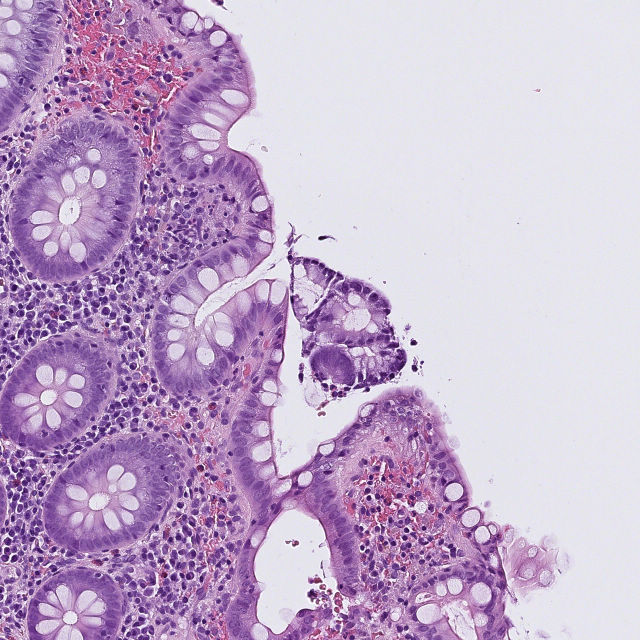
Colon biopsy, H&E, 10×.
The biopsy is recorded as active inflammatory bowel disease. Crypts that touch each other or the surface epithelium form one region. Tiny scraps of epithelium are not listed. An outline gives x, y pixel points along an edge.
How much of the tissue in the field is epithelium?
About 50%.
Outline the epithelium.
61,0 0,0 0,56 12,61 10,68 0,66 0,135 47,77
104,117 62,121 12,197 13,240 44,280 84,275 126,236 138,199 140,153 129,134; excluding 86,170 89,173 87,182 89,190 82,200 79,217 73,224 75,232 68,235 68,241 65,243 63,235 58,232 61,225 60,209 71,196 65,188 65,179 73,179 79,170
137,0 163,20 175,37 199,44 205,60 202,75 168,104 161,133 163,158 185,180 227,186 245,207 240,234 196,261 165,291 150,332 157,372 164,386 178,395 199,395 217,387 256,336 262,338 261,373 241,403 229,436 235,476 249,501 252,518 237,552 237,593 226,615 226,630 232,639 306,639 320,627 326,614 319,608 302,609 278,633 257,614 261,589 255,559 272,524 289,510 306,513 322,527 339,590 352,600 366,595 359,578 357,533 336,476 340,463 379,429 390,430 395,438 417,443 423,450 447,516 474,551 467,561 428,576 412,589 407,600 411,624 423,639 463,639 442,611 457,602 469,612 477,639 511,639 511,622 493,579 504,574 500,547 508,529 487,520 472,504 470,487 447,443 444,425 438,415 428,411 429,404 419,389 400,387 369,402 356,420 323,443 311,460 289,474 279,473 274,405 266,403 264,396 280,393 289,311 294,312 299,327 317,339 320,349 310,361 317,376 343,385 371,387 394,378 407,361 389,320 391,306 380,291 366,282 345,279 316,258 298,257 292,264 301,265 313,284 329,290 318,307 311,311 298,294 288,293 278,302 269,294 263,298 253,284 216,311 227,319 231,341 223,344 208,338 206,347 212,360 204,363 199,358 202,344 187,333 195,326 198,310 218,289 238,278 239,261 248,275 271,254 275,244 274,208 260,170 250,157 228,145 229,131 252,106 253,75 235,37 208,16 198,15 177,0
103,349 84,337 67,336 32,351 11,375 0,401 6,435 21,447 44,451 84,430 114,382
178,450 153,435 130,435 89,452 47,496 47,532 86,554 140,539 170,505 182,463
118,589 93,569 61,573 29,605 30,639 113,639 123,615